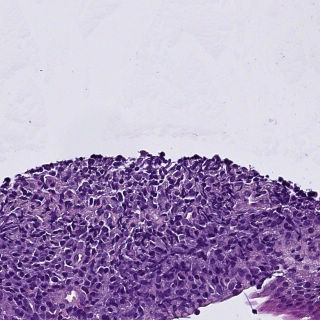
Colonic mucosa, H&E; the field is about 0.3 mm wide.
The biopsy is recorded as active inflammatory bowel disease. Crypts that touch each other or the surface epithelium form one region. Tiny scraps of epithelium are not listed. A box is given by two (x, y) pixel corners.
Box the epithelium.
(255, 271)-(319, 319)
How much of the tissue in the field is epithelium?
About 5%.